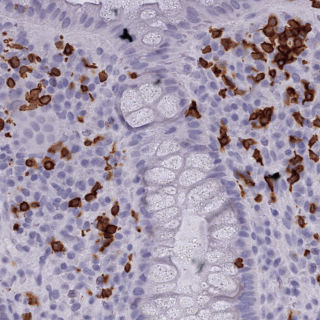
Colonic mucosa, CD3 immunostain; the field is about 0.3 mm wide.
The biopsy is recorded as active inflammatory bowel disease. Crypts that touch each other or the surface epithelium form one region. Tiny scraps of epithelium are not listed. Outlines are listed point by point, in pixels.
Epithelium:
0,0 6,18 105,34 127,70 113,107 140,216 129,318 261,319 245,195 185,78 209,27 319,0
37,115 23,122 18,127 16,135 23,147 45,151 57,141 58,130 51,117
Epithelium makes up about 35% of the tissue, in 2 regions, 1 cut by the border.